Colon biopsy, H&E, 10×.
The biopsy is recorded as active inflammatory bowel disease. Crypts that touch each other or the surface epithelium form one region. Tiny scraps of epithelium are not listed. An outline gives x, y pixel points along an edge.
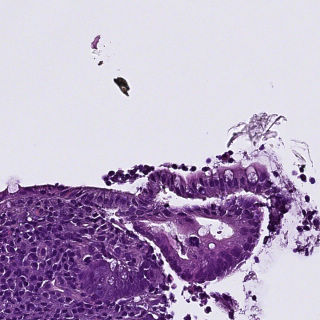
Epithelium makes up about 35% of the tissue, in 2 regions, 1 cut by the border.
Epithelium:
277,189 267,169 253,162 187,176 157,171 135,192 58,183 20,186 15,192 6,188 0,191 0,202 51,197 113,210 160,251 180,278 204,283 225,276 250,256 264,219 265,204 253,198 222,204 213,200 239,192 273,199
161,268 149,251 129,251 92,263 80,274 80,282 91,296 114,301 137,296 152,287